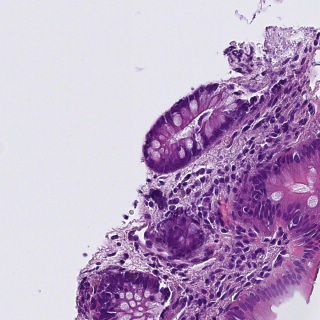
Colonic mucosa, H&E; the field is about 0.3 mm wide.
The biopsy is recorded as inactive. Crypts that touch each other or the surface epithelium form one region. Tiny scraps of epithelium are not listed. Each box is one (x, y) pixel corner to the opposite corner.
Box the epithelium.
(142, 83) to (254, 175)
(225, 97) to (319, 319)
(146, 212) to (205, 260)
(91, 270) to (179, 319)
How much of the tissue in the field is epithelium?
About 40%.